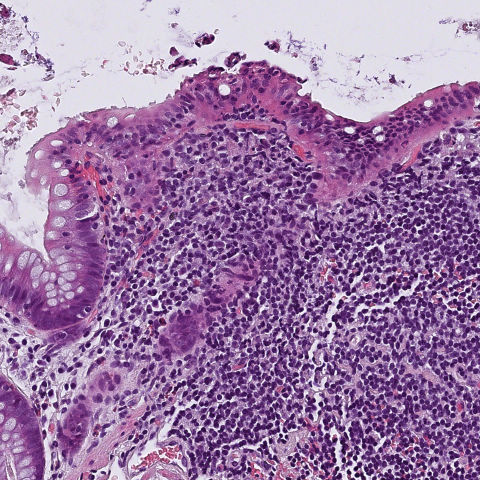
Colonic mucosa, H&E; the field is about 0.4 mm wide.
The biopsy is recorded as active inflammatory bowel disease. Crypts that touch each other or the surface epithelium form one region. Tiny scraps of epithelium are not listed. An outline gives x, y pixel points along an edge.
Epithelium:
479,80 440,85 358,121 300,94 301,80 269,62 246,61 237,73 210,66 185,77 173,97 150,108 89,112 29,152 26,182 35,193 47,192 45,252 20,242 0,223 0,304 46,332 75,327 92,313 103,288 106,252 83,160 87,151 132,166 151,158 175,132 245,104 263,109 316,162 323,193 335,198 468,117 479,102
0,374 0,479 44,479 47,459 35,412
115,371 103,371 90,381 60,421 56,438 68,454 75,455 81,449 91,427 95,407 120,383 121,377
196,314 188,310 179,312 171,318 167,333 160,339 164,353 179,356 193,348 200,335 200,323
Epithelium makes up about 20% of the tissue, in 4 regions, 2 cut by the border.